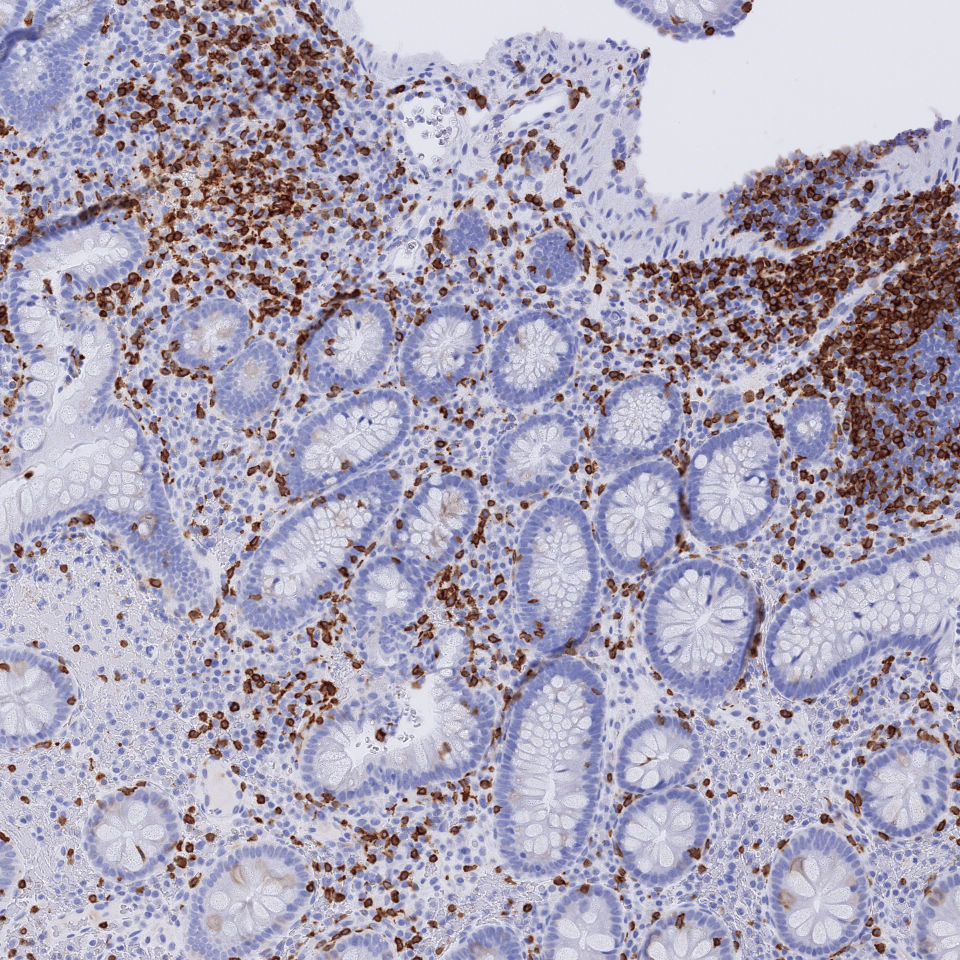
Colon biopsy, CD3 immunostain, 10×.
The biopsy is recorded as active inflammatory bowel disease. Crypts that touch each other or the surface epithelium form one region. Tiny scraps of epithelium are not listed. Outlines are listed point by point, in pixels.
Epithelium makes up about 35% of the tissue, in 29 regions, 12 cut by the border.
Epithelium:
111,0 0,0 0,98 25,132 41,130 72,95 79,53 107,21
615,0 618,6 659,34 683,39 729,35 754,4 754,0
91,206 22,233 7,259 8,323 26,375 0,488 27,482 2,503 0,564 76,518 107,529 181,612 201,620 216,603 211,573 178,524 144,428 117,398 121,336 89,310 99,292 136,270 146,233 118,207; excluding 107,441 106,447 104,449 94,452 89,457 82,456 73,459 65,467 60,467 58,460 64,453 70,453 81,445 91,444 93,442 100,442 103,440; excluding 62,368 68,373 62,379 62,386 64,388 78,381 80,381 83,386 77,390 70,398 62,401 55,414 54,419 48,422 47,416 50,413 53,405 55,383 59,377 60,369; excluding 118,254 116,258 114,258 110,254 100,256 95,261 87,265 82,264 62,271 60,273 60,282 57,286 58,293 56,295 54,293 54,288 51,284 51,280 48,278 43,279 40,273 41,271 46,272 55,267 54,265 50,264 51,260 53,260 56,264 59,264 63,261 65,257 81,250 85,251 86,244 88,244 91,249 100,247 114,249
481,212 467,210 456,219 448,233 448,250 452,254 466,255 479,251 489,240 491,227
550,231 535,241 528,255 528,272 538,282 567,284 583,272 587,255 578,253 568,238 557,231
196,305 172,331 178,360 220,374 213,396 224,416 247,420 270,410 284,374 275,349 255,334 249,313 238,304 217,299
381,304 359,298 334,305 299,333 299,367 311,389 333,393 361,389 381,376 394,343 394,324
468,307 448,304 429,310 405,340 403,383 415,398 429,405 441,405 451,397 482,351 482,322
557,314 529,311 512,319 499,334 491,355 490,376 494,392 510,405 532,405 556,393 568,380 577,343
779,436 758,423 708,441 684,467 644,463 676,437 681,398 659,375 626,380 605,401 592,439 601,463 611,469 629,467 607,487 597,508 597,532 611,566 623,574 637,574 662,565 686,523 712,546 732,546 754,536 769,522 778,499
395,391 354,396 299,428 280,467 278,489 290,500 314,500 264,543 241,583 237,607 253,630 290,629 323,604 396,509 403,489 397,472 354,477 386,459 408,434 410,407
467,477 444,473 425,480 395,520 390,552 368,562 351,587 349,614 362,644 413,690 428,675 438,677 435,731 402,748 374,750 354,767 345,751 350,737 369,724 374,739 385,743 406,713 394,688 366,688 315,720 299,764 304,788 325,804 347,806 457,781 479,767 493,739 497,707 468,680 472,634 450,625 418,642 413,625 477,527 481,498
564,498 550,499 529,519 514,573 521,638 548,657 511,699 492,791 497,850 519,878 543,879 569,866 600,799 604,688 580,662 558,659 590,636 599,553 587,515
571,420 559,413 532,416 500,442 493,454 492,473 503,495 512,500 535,498 563,476 579,445
803,396 796,401 787,418 788,439 798,456 809,461 817,460 834,440 836,424 824,400
694,560 671,570 653,590 644,615 644,645 670,685 690,699 716,703 743,683 766,607 744,574
959,529 832,571 799,593 765,638 773,690 809,700 897,651 920,657 936,693 959,707 951,666 959,665
0,648 0,751 13,753 52,741 69,721 78,693 63,664 27,647
661,713 626,731 615,766 620,788 637,798 620,818 614,847 631,876 648,886 679,879 701,856 711,828 705,800 680,787 702,761 700,737 683,719
930,735 897,744 861,771 858,801 876,829 898,838 913,837 930,829 946,810 950,761
1,831 0,910 8,900 12,889 17,883 22,872 21,858 16,844 10,837
151,789 120,788 100,800 85,821 87,857 103,875 121,882 143,878 164,866 178,848 177,814 166,797; excluding 142,806 146,810 146,816 139,825 140,829 144,831 156,828 161,831 162,836 152,840 147,840 142,837 134,844 132,850 130,850 126,844 123,844 120,847 119,856 114,860 111,860 108,856 108,852 112,847 112,843 109,840 103,840 98,834 98,831 103,826 113,829 115,827 113,823 114,819 118,819 122,824 131,828 133,826 133,808 136,805
304,860 271,842 237,848 220,860 190,899 185,946 192,956 244,959 283,935 314,891; excluding 213,896 222,893 230,898 236,890 247,889 250,885 248,876 250,870 260,874 260,880 265,886 279,887 277,897 282,902 282,907 278,911 273,911 268,907 265,909 267,918 257,919 252,899 243,899 241,906 231,911 227,908 217,909 212,901
615,894 599,885 583,885 563,896 546,923 544,959 563,959 558,954 563,954 565,948 576,953 575,959 620,959 623,911
813,826 779,849 769,899 781,939 796,952 824,957 859,933 870,907 870,877 845,836
959,873 939,882 916,915 917,948 925,959 959,959
394,953 380,935 365,932 326,946 312,959 394,959
519,940 511,930 498,925 486,925 473,932 442,959 523,959
736,950 719,919 699,909 679,909 647,934 640,959 736,959